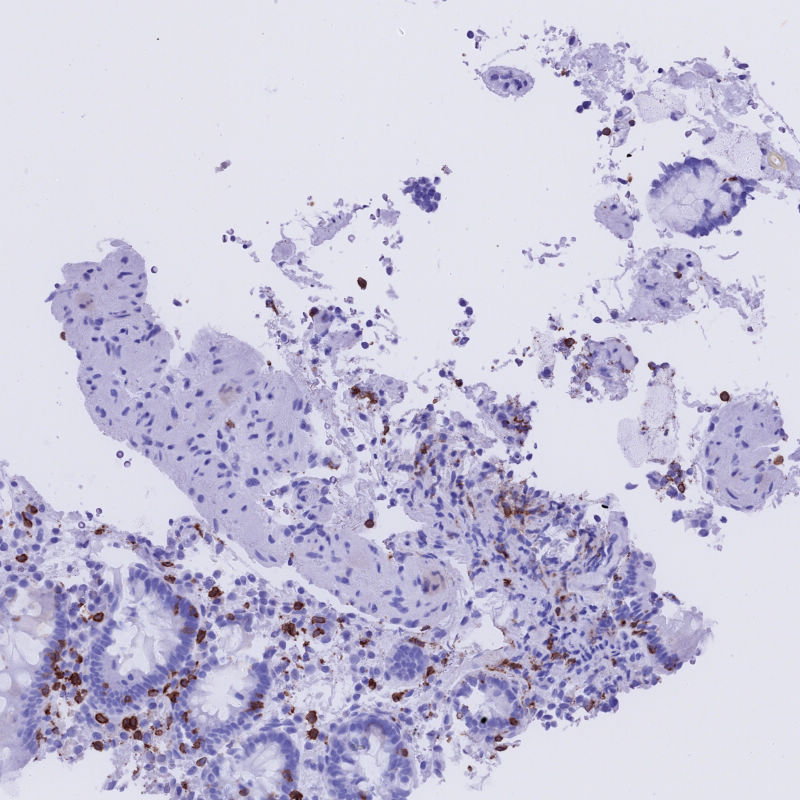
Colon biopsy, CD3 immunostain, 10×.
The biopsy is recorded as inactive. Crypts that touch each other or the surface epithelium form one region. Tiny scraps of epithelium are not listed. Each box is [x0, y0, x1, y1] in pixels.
Epithelium:
[402, 176, 441, 212]
[648, 157, 755, 238]
[0, 572, 70, 780]
[86, 560, 200, 716]
[172, 611, 302, 799]
[608, 545, 711, 674]
[323, 712, 419, 799]
[385, 643, 430, 685]
[451, 671, 527, 736]
Epithelium makes up about 20% of the tissue, in 9 regions, 3 cut by the border.